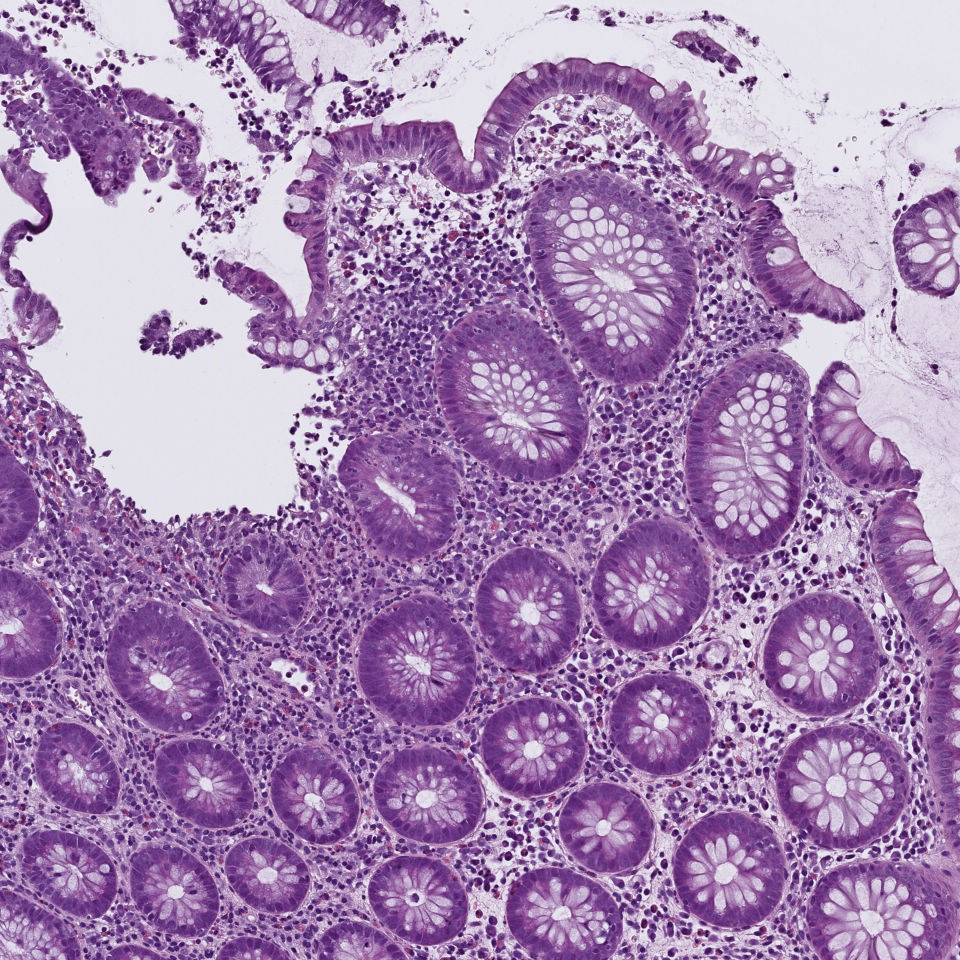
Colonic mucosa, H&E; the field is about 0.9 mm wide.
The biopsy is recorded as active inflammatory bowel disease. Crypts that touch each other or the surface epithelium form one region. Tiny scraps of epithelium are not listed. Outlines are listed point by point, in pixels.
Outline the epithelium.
0,32 0,74 30,74 42,85 51,112 48,115 33,103 12,96 2,102 4,126 16,133 19,145 7,151 0,171 10,188 37,212 39,220 24,219 3,236 0,271 17,290 13,311 19,327 44,342 54,334 59,314 45,296 31,288 20,270 11,267 10,261 17,242 42,233 54,214 42,176 30,166 33,154 41,148 51,159 60,161 74,149 95,193 109,201 133,180 140,148 132,133 117,124 61,66
125,91 122,97 129,108 145,116 169,122 177,128 179,134 172,151 177,173 186,190 191,193 200,191 206,177 197,160 201,141 197,128 189,121 183,109 177,110 142,90
167,0 179,24 179,42 188,53 195,54 204,40 236,48 267,91 284,94 297,111 311,104 313,97 298,75 287,35 255,0
865,311 809,266 774,200 791,189 796,171 784,156 768,150 752,155 711,141 704,90 696,99 686,82 669,88 636,68 582,57 545,61 517,74 488,110 477,131 471,159 465,156 448,121 371,122 324,135 328,149 322,152 313,147 301,170 311,175 296,179 288,189 290,195 304,200 306,207 302,211 292,207 284,216 286,226 304,239 302,254 310,281 304,314 298,315 284,291 263,273 237,262 222,261 215,268 227,287 259,310 250,325 250,349 266,367 317,375 331,372 353,351 352,333 334,319 322,317 329,294 328,202 345,167 418,159 453,192 476,193 498,182 517,132 540,103 559,95 610,98 628,107 705,188 732,199 744,211 743,258 756,287 771,302 790,313 811,314 839,325 860,320
281,0 307,19 355,39 383,41 400,18 397,9 382,0
672,38 678,48 685,49 705,61 718,63 729,73 735,73 741,65 741,61 736,55 718,43 703,28 681,31
149,152 143,158 144,162 142,168 149,181 155,183 164,177 164,174 158,166 158,159 156,156
570,171 528,205 524,229 538,285 593,372 623,386 653,380 689,325 698,287 691,251 633,183; excluding 596,272 603,271 615,275 622,274 632,281 634,287 630,290 621,291 617,288 611,287 596,274
952,187 914,204 893,233 902,279 912,290 936,298 953,295 959,286 954,247 959,231 959,190
139,344 142,351 150,350 154,355 168,355 180,360 188,352 212,343 218,335 210,329 189,330 171,338 171,317 168,311 163,310 160,314 153,315 143,327 143,336
476,313 437,351 437,393 450,429 475,457 515,481 567,472 590,427 571,368 529,317
777,353 756,352 725,368 687,428 691,510 713,544 734,556 775,546 802,496 809,382
838,361 816,387 814,432 818,448 839,477 894,493 875,523 872,557 889,597 932,660 926,743 943,832 959,862 959,594 936,560 916,503 919,471 895,443 862,420 858,376
0,439 0,554 13,550 27,539 37,523 40,506 29,478 8,446
359,439 343,456 338,476 382,553 405,561 444,546 453,535 460,490 452,460 404,435
0,568 0,675 23,679 57,660 63,625 44,585
129,609 110,636 107,669 113,687 157,729 186,733 204,726 224,695 204,642 179,612 163,603 148,601
250,539 229,562 224,592 241,620 278,635 299,622 311,596 288,549 275,538
417,596 383,613 366,629 357,676 369,701 388,718 415,727 440,726 464,710 477,660 468,635 443,601
522,548 489,569 476,598 477,620 498,660 534,674 568,656 582,607 562,561 545,551
671,521 632,525 598,563 592,584 598,621 611,640 632,651 665,648 680,640 708,603 709,559 698,542
813,593 777,615 763,651 770,688 790,707 834,716 870,694 884,657 858,607 832,593
55,724 39,741 35,757 39,785 52,800 73,811 97,815 110,811 120,788 115,760 88,729 70,722
161,751 155,778 179,814 209,828 233,825 247,815 253,789 230,752 202,739 179,740
306,746 293,752 274,771 272,802 293,832 312,844 328,845 347,837 355,828 359,798 339,763 323,749
397,753 375,780 374,798 386,822 407,838 433,845 468,836 483,811 475,772 453,754 430,746
548,698 529,698 502,709 482,735 488,770 502,789 519,798 564,786 579,773 587,750 576,717
655,674 629,683 609,717 610,736 637,768 668,777 682,773 705,751 712,718 696,685 673,674
835,725 804,734 788,748 776,795 799,833 822,848 848,850 896,823 910,776 892,740 859,725
0,890 0,959 81,959 77,939 58,917 12,891
23,844 20,868 48,900 80,918 108,910 118,876 104,850 84,837 58,830 37,832
149,844 131,861 131,893 136,905 161,930 185,938 201,935 212,925 220,907 212,876 183,849
235,847 227,857 226,874 244,902 269,914 284,914 300,906 311,876 296,852 269,838 253,838
375,873 368,888 370,904 381,922 401,938 434,946 453,938 464,927 470,909 468,896 455,874 440,861 401,856
511,887 506,902 508,926 529,951 545,959 608,959 624,933 623,917 598,883 567,869 546,867 525,874
573,795 563,809 559,831 577,860 610,874 633,868 645,858 655,826 637,796 610,783 597,783
728,812 700,821 677,849 672,866 683,904 713,925 736,930 774,911 787,866 769,827
809,901 808,937 822,959 942,959 959,925 959,873 853,862 829,873
106,959 172,959 139,945 123,945 114,949
218,959 290,959 273,942 249,937 238,938 227,944
318,959 407,959 395,943 362,922 331,928 323,936
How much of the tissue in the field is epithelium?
About 50%.